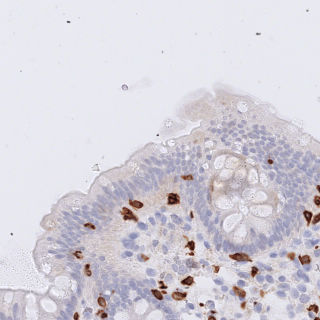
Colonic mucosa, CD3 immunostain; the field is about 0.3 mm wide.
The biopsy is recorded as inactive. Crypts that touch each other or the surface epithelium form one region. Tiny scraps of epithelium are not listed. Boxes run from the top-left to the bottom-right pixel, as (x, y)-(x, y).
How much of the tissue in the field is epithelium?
About 65%.
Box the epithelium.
(0, 87)-(319, 319)